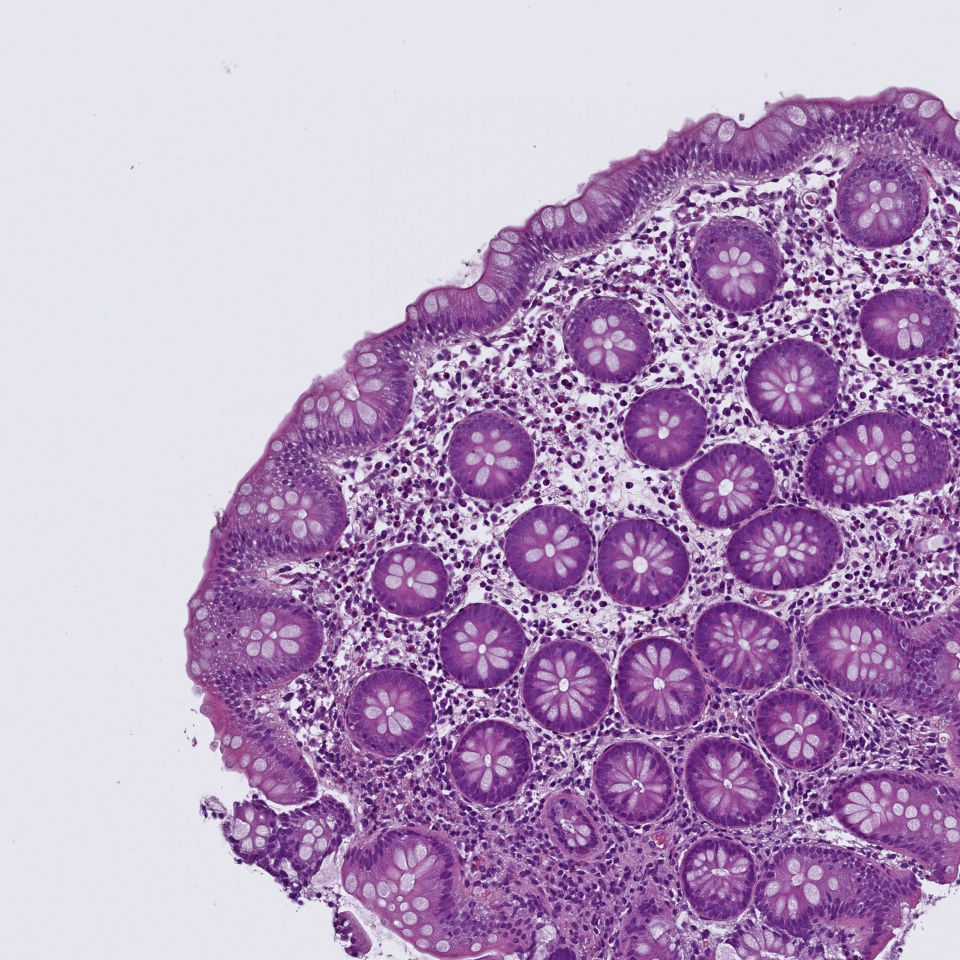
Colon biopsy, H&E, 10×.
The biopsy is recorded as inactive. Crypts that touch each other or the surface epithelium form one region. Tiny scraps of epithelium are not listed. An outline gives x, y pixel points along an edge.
Epithelium makes up about 55% of the tissue, in 26 regions, 5 cut by the border.
Epithelium:
939,98 909,87 853,100 794,97 749,127 710,114 659,149 597,174 568,202 501,230 474,284 425,292 402,322 367,334 338,376 299,398 212,531 205,574 188,603 186,670 204,694 202,711 225,765 267,799 293,807 287,813 261,801 235,807 222,832 242,860 266,870 297,904 324,862 339,860 345,891 436,958 578,959 536,891 506,887 476,898 461,883 456,852 438,834 400,827 371,840 357,833 343,803 317,797 311,768 262,709 268,694 317,660 323,632 312,612 260,585 260,570 318,556 341,537 349,518 330,465 402,430 421,358 451,338 499,331 548,265 610,243 689,178 764,181 821,151 850,150 837,192 841,228 868,250 907,241 925,218 933,170 959,169 959,118
722,218 699,234 693,268 709,300 744,314 774,293 781,257 774,239 750,220
594,298 579,305 564,324 565,346 584,375 621,384 648,364 652,339 642,316 626,302
801,338 769,347 753,361 745,378 747,397 764,419 788,429 822,417 835,402 840,373 831,357
863,308 860,327 866,343 897,361 940,351 950,341 956,319 949,300 929,290 894,289 873,297
489,411 469,417 455,428 448,458 454,479 467,494 497,502 527,482 536,457 522,426
543,505 527,511 505,536 505,555 521,582 554,593 584,576 592,543 587,526 577,515 560,506
673,388 649,391 630,407 624,423 631,454 663,471 692,458 705,440 708,426 703,407
690,467 680,494 694,521 723,530 752,519 726,548 727,562 739,580 754,588 782,592 812,586 832,571 843,545 837,525 827,515 802,505 751,518 776,486 771,466 758,450 727,443
805,472 806,488 815,499 861,507 939,489 947,477 950,453 941,438 918,420 899,413 870,412 823,437
408,545 388,552 376,564 372,590 388,611 417,619 438,608 450,581 438,557 423,547
494,603 475,603 462,609 447,624 440,640 441,659 448,673 473,689 495,687 510,678 527,645 519,623
618,522 600,544 597,573 604,590 615,601 640,608 673,601 686,584 691,565 681,540 654,520
653,636 625,652 619,661 616,688 620,705 632,722 664,733 697,719 707,690 697,665 680,644
696,625 695,650 720,682 749,692 773,685 788,672 794,650 776,618 738,602 716,604
834,608 808,633 812,666 856,698 936,719 956,775 863,772 834,789 829,808 852,835 912,856 949,884 959,873 959,596 918,630 871,607
400,670 383,670 367,677 354,689 348,704 351,738 363,749 388,757 414,748 434,714 425,684
488,720 474,724 459,740 450,759 450,771 466,797 484,805 496,805 514,797 531,771 532,756 527,738 520,729 507,722
559,640 533,657 526,670 522,695 538,723 557,733 571,733 590,727 605,713 612,678 592,648 579,641
615,744 594,767 594,787 611,814 630,824 660,818 675,790 668,763 644,742
701,741 688,757 685,787 695,809 707,820 730,829 743,829 765,820 777,801 778,789 764,763 741,742 728,738
768,696 756,715 757,730 766,747 797,770 811,771 830,761 843,736 837,718 828,707 801,691 781,691
553,796 545,807 544,822 554,842 577,858 594,853 600,843 599,830 581,801 565,794
644,895 636,901 625,921 619,959 682,959 683,937 675,912 657,894
680,868 686,897 709,920 729,921 756,905 760,919 743,923 728,941 739,959 875,959 924,894 911,871 816,842 783,848 760,879 753,856 719,838 696,844
338,913 334,920 334,927 336,931 348,941 349,944 346,948 347,953 358,959 363,958 371,948 371,943 366,932 352,914 341,912